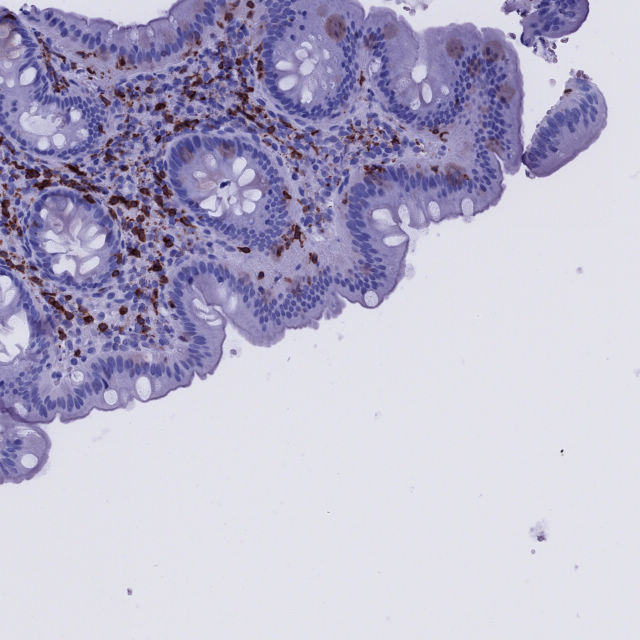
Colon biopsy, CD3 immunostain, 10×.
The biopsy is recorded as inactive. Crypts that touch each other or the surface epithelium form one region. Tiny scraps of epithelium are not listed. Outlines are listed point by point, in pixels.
Epithelium:
604,96 579,72 527,145 518,54 490,28 416,32 392,10 354,0 183,0 165,17 132,25 52,5 0,9 0,125 38,156 64,160 92,150 109,110 83,86 50,90 23,20 113,73 181,60 240,16 256,22 261,79 290,114 330,122 372,85 388,112 447,150 440,162 358,169 335,201 338,235 317,241 297,224 291,188 269,154 239,137 180,140 167,159 178,198 246,259 197,259 169,278 179,342 166,355 102,355 54,382 43,313 21,279 0,266 0,335 18,322 29,332 15,355 0,340 0,486 42,471 54,421 155,401 205,379 220,362 229,326 268,346 348,304 377,308 405,275 409,228 483,213 497,204 505,177 521,168 530,177 552,176 599,136
500,9 506,15 518,14 522,32 515,38 520,44 533,47 545,38 560,38 578,31 588,18 590,4 588,0 506,0
43,195 32,210 29,240 47,277 76,291 112,283 122,265 122,250 113,221 99,202 64,189
Epithelium makes up about 65% of the tissue, in 3 regions, 2 cut by the border.